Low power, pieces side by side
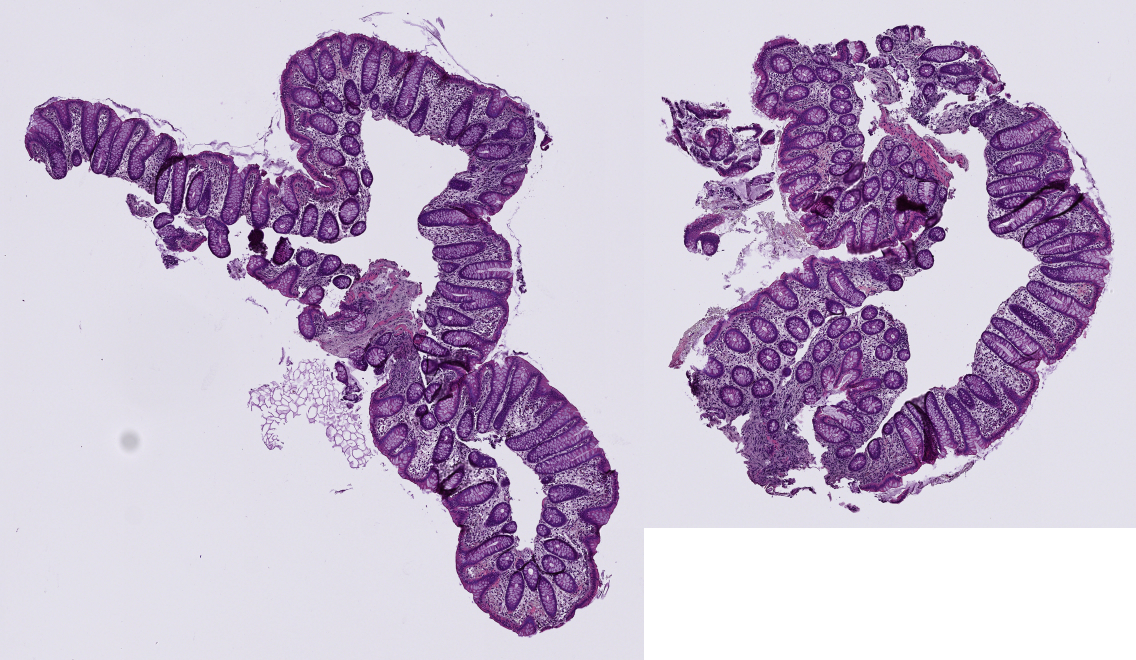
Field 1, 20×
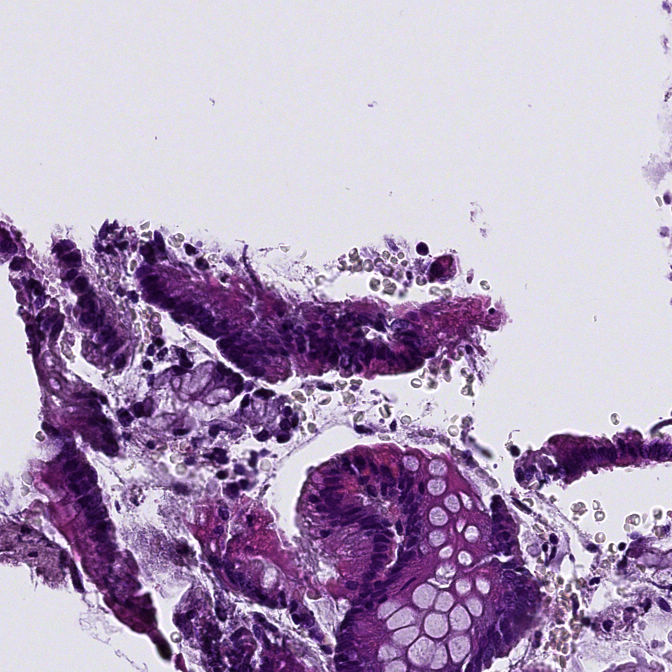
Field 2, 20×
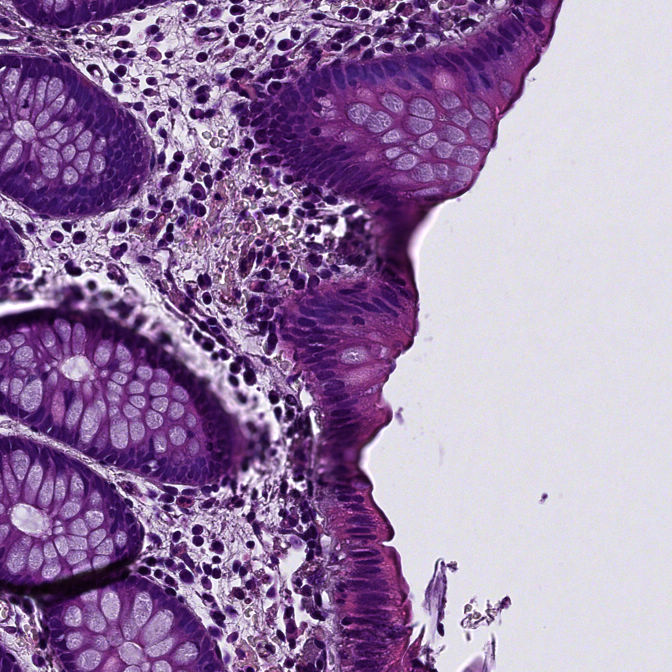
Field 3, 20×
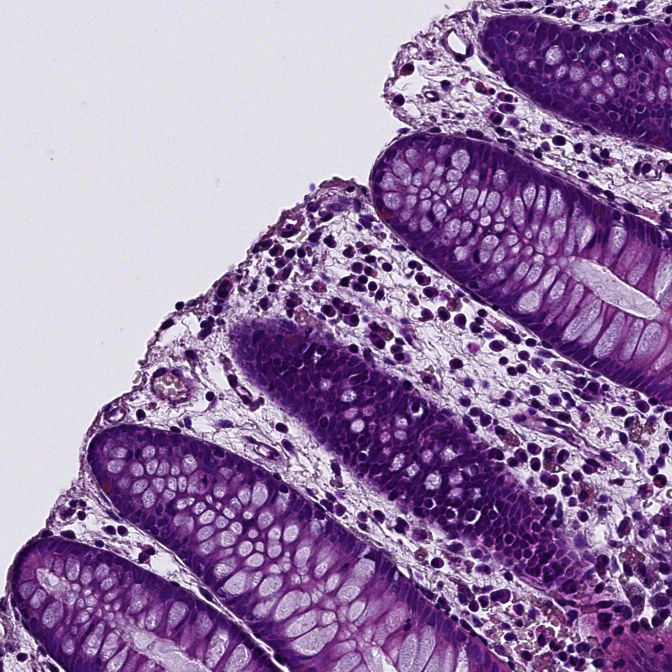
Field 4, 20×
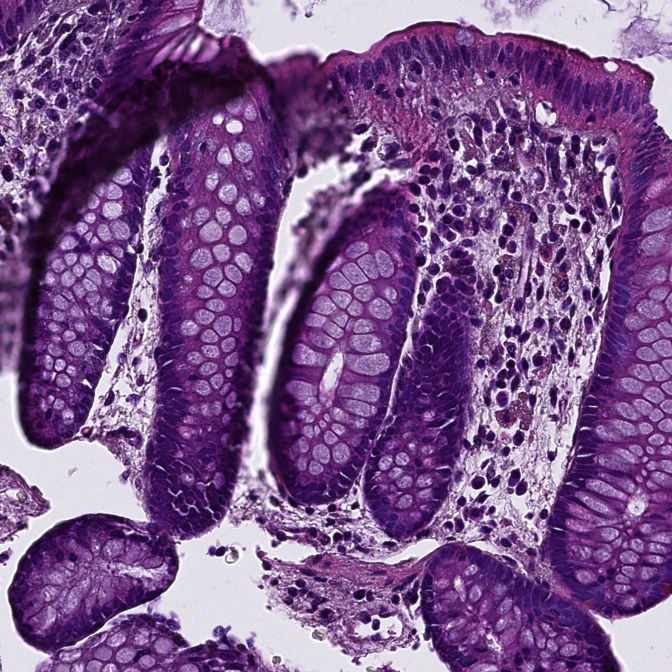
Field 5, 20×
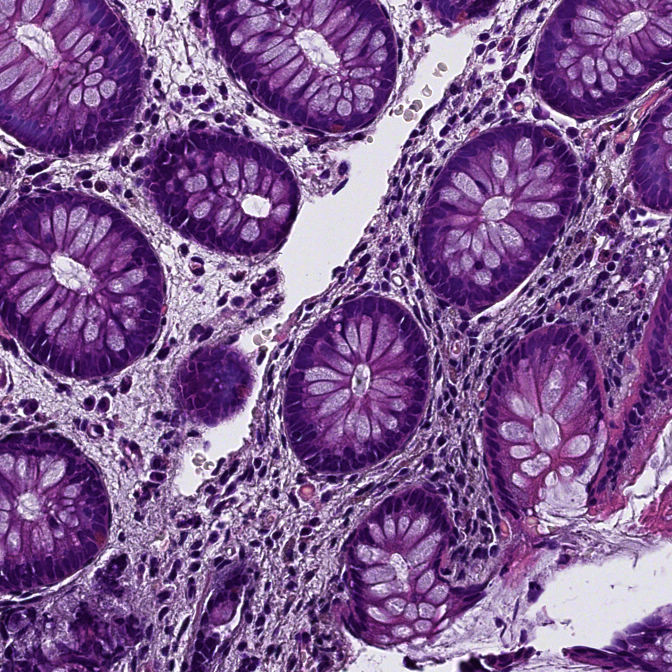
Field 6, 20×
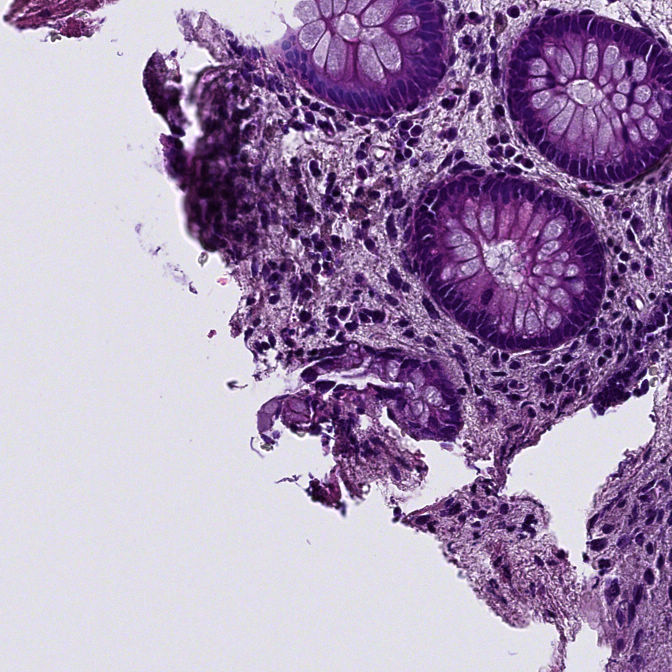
Colon biopsy, hematoxylin and eosin, low and high power.
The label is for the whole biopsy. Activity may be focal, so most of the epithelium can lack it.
No active colitis: no neutrophils within the epithelium.